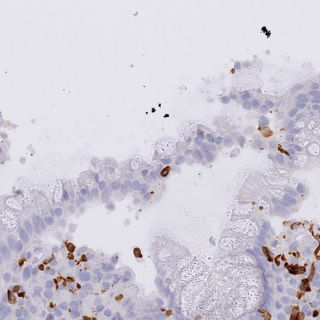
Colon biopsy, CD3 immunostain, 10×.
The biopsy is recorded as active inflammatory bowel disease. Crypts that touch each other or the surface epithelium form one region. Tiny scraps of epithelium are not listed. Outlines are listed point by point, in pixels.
Epithelium:
319,74 288,88 276,79 270,90 234,86 219,102 242,109 245,116 227,110 210,124 190,122 177,138 159,138 148,159 134,155 119,162 94,156 77,177 49,184 20,176 19,185 0,196 0,269 92,204 103,204 111,212 116,201 131,198 142,212 183,164 207,167 223,151 230,150 235,158 250,147 264,152 267,164 243,174 227,223 210,240 216,248 213,255 194,257 170,237 159,237 149,257 155,263 154,284 162,307 110,319 272,319 275,289 268,245 275,229 270,219 291,217 310,194 307,183 293,174 319,167
Epithelium makes up about 65% of the tissue, in 1 region, 1 cut by the border.